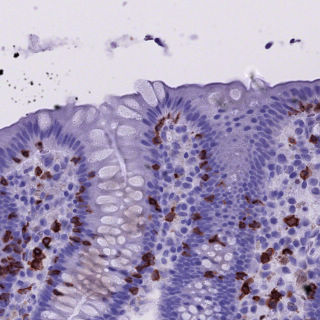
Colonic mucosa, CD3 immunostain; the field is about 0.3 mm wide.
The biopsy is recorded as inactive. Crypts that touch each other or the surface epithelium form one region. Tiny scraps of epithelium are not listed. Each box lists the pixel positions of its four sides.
Epithelium makes up about 60% of the tissue, in 2 regions, 2 cut by the border.
Epithelium:
left=0, top=79, right=319, bottom=319
left=305, top=263, right=319, bottom=319